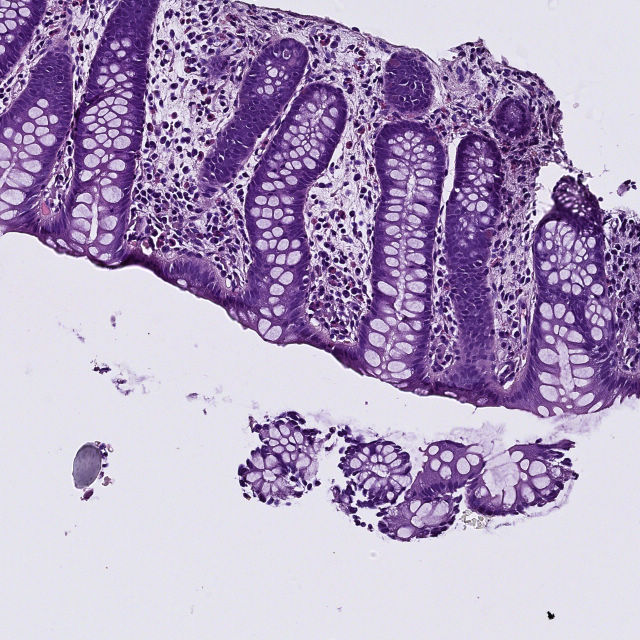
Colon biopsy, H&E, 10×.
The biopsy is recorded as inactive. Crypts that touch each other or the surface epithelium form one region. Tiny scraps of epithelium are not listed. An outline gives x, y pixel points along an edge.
Epithelium:
0,116 5,231 105,269 147,269 218,305 268,343 310,346 420,396 541,418 579,416 639,398 639,377 622,371 613,357 621,325 615,283 606,277 603,214 583,180 570,175 554,187 554,206 532,236 537,294 524,370 509,386 495,374 488,259 505,175 496,143 484,134 465,137 456,151 444,248 460,357 432,376 434,248 447,152 426,125 392,122 376,138 381,192 372,300 355,341 331,340 307,312 312,256 305,206 347,124 349,106 337,87 317,82 302,91 259,162 244,204 252,262 243,284 228,282 203,260 158,257 127,242 161,0 118,4 75,113 74,66 62,42 38,62 26,89; excluding 73,121 74,170 71,189 65,205 58,212 53,213 42,201 42,193 51,178 59,151 67,136 70,122
49,0 0,0 0,81 21,59
292,38 271,42 251,63 235,113 199,170 198,188 203,199 211,199 237,175 257,140 294,94 309,60 307,48
399,51 392,56 384,69 384,98 401,114 425,113 435,98 436,90 431,71 423,57 411,51
519,97 504,100 494,117 495,128 505,138 512,141 523,138 529,133 534,118 531,108
293,412 271,423 255,425 252,430 262,445 239,465 239,485 266,503 287,497 299,499 317,473 322,442 316,431 304,427
339,465 367,507 390,508 380,530 405,542 443,533 455,517 449,495 459,490 465,492 469,508 487,517 515,516 553,501 566,478 558,461 570,444 562,440 513,446 508,454 514,459 517,479 511,501 505,491 494,493 488,486 484,456 470,444 449,439 428,444 417,472 409,454 383,438 356,442
Epithelium makes up about 55% of the tissue, in 7 regions, 2 cut by the border.